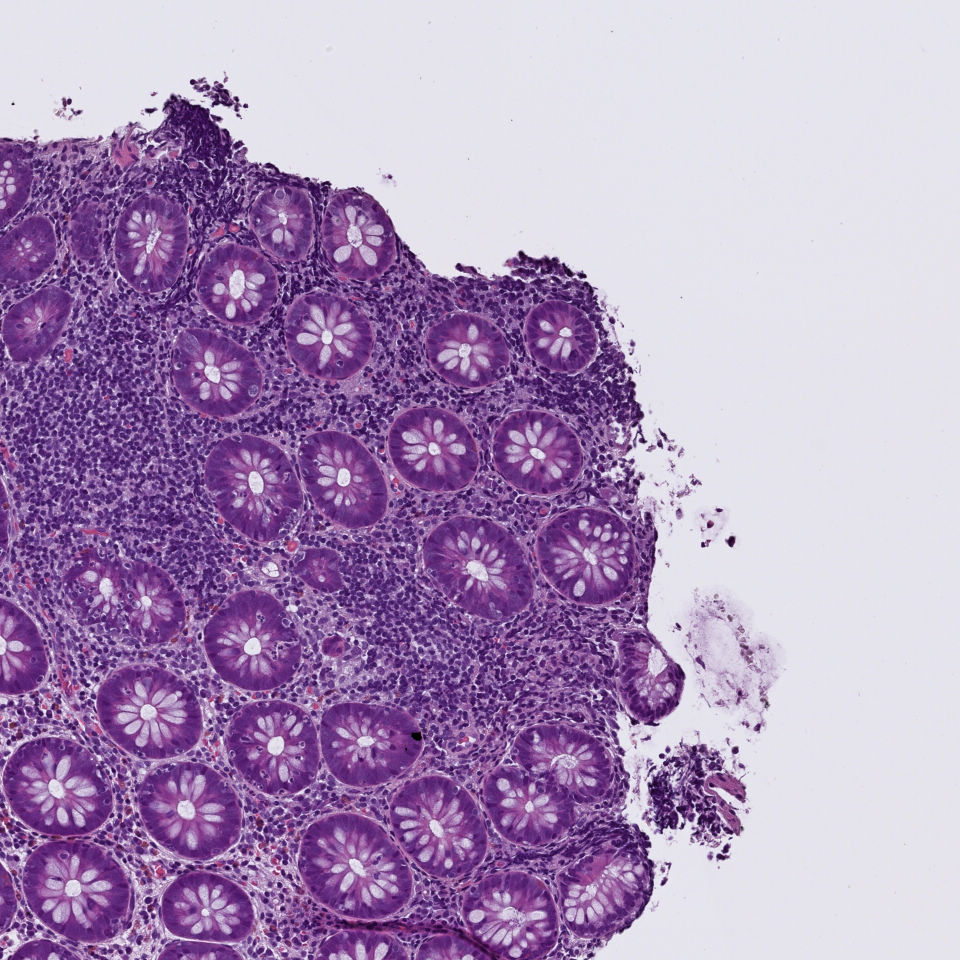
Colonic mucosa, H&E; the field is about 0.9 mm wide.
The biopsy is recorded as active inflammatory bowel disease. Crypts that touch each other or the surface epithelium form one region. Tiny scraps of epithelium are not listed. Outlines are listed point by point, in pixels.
Epithelium:
(46, 219) (33, 217) (0, 241) (1, 282) (31, 281) (51, 266) (57, 253) (57, 242)
(14, 144) (0, 146) (0, 228) (22, 209) (33, 179) (27, 154)
(83, 208) (73, 218) (71, 245) (81, 258) (92, 260) (101, 252) (101, 215) (96, 209)
(143, 197) (133, 202) (119, 220) (115, 256) (131, 285) (144, 292) (168, 288) (178, 275) (189, 240) (189, 226) (182, 210) (172, 202)
(225, 245) (205, 262) (198, 292) (203, 303) (218, 318) (230, 324) (245, 325) (260, 318) (272, 305) (277, 293) (277, 278) (255, 252) (245, 247)
(279, 183) (258, 200) (251, 211) (251, 224) (267, 248) (283, 259) (294, 260) (310, 245) (313, 214) (304, 193)
(348, 190) (337, 195) (325, 213) (323, 243) (332, 268) (350, 278) (366, 280) (380, 274) (391, 263) (396, 252) (396, 234) (390, 218) (375, 199) (358, 190)
(64, 291) (45, 288) (10, 311) (3, 326) (3, 338) (12, 357) (22, 362) (34, 361) (51, 349) (71, 311) (71, 298)
(183, 333) (174, 347) (171, 371) (184, 398) (199, 411) (218, 417) (247, 408) (262, 383) (252, 355) (212, 331)
(304, 297) (287, 319) (289, 352) (309, 373) (333, 381) (349, 378) (369, 359) (374, 338) (367, 318) (341, 297) (328, 293)
(430, 331) (426, 340) (428, 358) (450, 381) (475, 389) (503, 376) (509, 351) (503, 336) (489, 322) (471, 314) (456, 314)
(551, 300) (530, 316) (527, 323) (529, 349) (546, 366) (557, 371) (573, 372) (592, 359) (597, 348) (597, 337) (582, 312) (565, 301)
(0, 476) (0, 566) (7, 552) (10, 515) (9, 502)
(229, 438) (210, 456) (205, 469) (218, 510) (258, 541) (267, 542) (289, 532) (303, 495) (288, 458) (276, 445) (260, 438)
(311, 436) (300, 450) (300, 467) (317, 507) (349, 529) (374, 524) (384, 515) (389, 498) (375, 459) (346, 434)
(401, 416) (389, 435) (389, 450) (404, 478) (438, 492) (453, 491) (472, 479) (479, 463) (477, 447) (458, 418) (437, 408) (414, 409)
(515, 413) (503, 424) (494, 443) (494, 459) (502, 475) (537, 495) (549, 495) (571, 485) (583, 463) (572, 431) (546, 413) (532, 410)
(585, 507) (553, 520) (537, 540) (537, 554) (545, 575) (561, 593) (574, 602) (596, 606) (615, 600) (626, 590) (634, 573) (637, 548) (630, 530) (616, 515)
(0, 598) (0, 692) (22, 694) (42, 681) (48, 658) (31, 619) (12, 602)
(66, 567) (63, 582) (72, 611) (100, 633) (157, 645) (184, 625) (183, 597) (158, 568) (100, 547) (80, 552)
(251, 590) (237, 594) (205, 630) (204, 644) (222, 678) (249, 691) (265, 691) (295, 674) (301, 639) (279, 602)
(307, 550) (296, 561) (297, 574) (310, 587) (320, 592) (330, 593) (339, 589) (346, 570) (340, 556) (326, 548)
(431, 534) (424, 546) (426, 568) (451, 600) (493, 621) (509, 618) (529, 603) (534, 585) (524, 549) (500, 526) (458, 517)
(630, 630) (619, 643) (620, 692) (635, 715) (654, 722) (678, 705) (686, 677) (654, 635) (646, 629)
(20, 748) (6, 769) (4, 785) (21, 820) (53, 836) (84, 835) (104, 823) (113, 796) (86, 749) (57, 737)
(103, 684) (98, 696) (100, 721) (129, 752) (160, 760) (189, 750) (200, 738) (203, 717) (198, 700) (172, 673) (130, 666)
(150, 774) (139, 788) (139, 808) (158, 842) (192, 860) (218, 855) (234, 843) (242, 812) (234, 791) (216, 772) (182, 762)
(249, 704) (228, 730) (231, 759) (247, 781) (267, 793) (303, 789) (317, 773) (320, 758) (313, 721) (294, 704)
(321, 722) (328, 767) (340, 780) (357, 787) (369, 787) (399, 775) (416, 760) (421, 749) (417, 726) (396, 709) (343, 703) (334, 706)
(598, 740) (560, 723) (524, 731) (513, 749) (521, 767) (499, 769) (484, 786) (484, 804) (498, 831) (518, 844) (561, 836) (577, 810) (601, 799) (611, 783) (612, 764)
(0, 863) (0, 934) (9, 923) (17, 906) (11, 879)
(43, 845) (27, 863) (23, 879) (38, 918) (76, 941) (97, 943) (119, 934) (130, 898) (121, 867) (92, 844)
(177, 879) (164, 894) (162, 917) (172, 933) (187, 941) (168, 946) (159, 959) (242, 959) (226, 944) (245, 938) (254, 926) (253, 906) (246, 893) (230, 880) (211, 873) (191, 873)
(316, 822) (304, 837) (298, 862) (312, 895) (356, 919) (382, 918) (406, 904) (413, 878) (381, 828) (352, 813)
(428, 776) (408, 784) (390, 807) (391, 826) (422, 869) (438, 878) (453, 879) (482, 861) (488, 846) (485, 827) (465, 790) (449, 779)
(647, 863) (618, 848) (596, 849) (560, 875) (560, 911) (551, 891) (527, 874) (488, 877) (465, 898) (470, 934) (435, 937) (416, 959) (539, 959) (556, 942) (560, 916) (578, 935) (604, 933) (642, 902)
(10, 959) (80, 959) (62, 946) (47, 940) (28, 943)
(317, 959) (409, 959) (395, 939) (362, 931) (333, 937) (321, 948)
Epithelium makes up about 40% of the tissue, in 38 regions, 9 cut by the border.